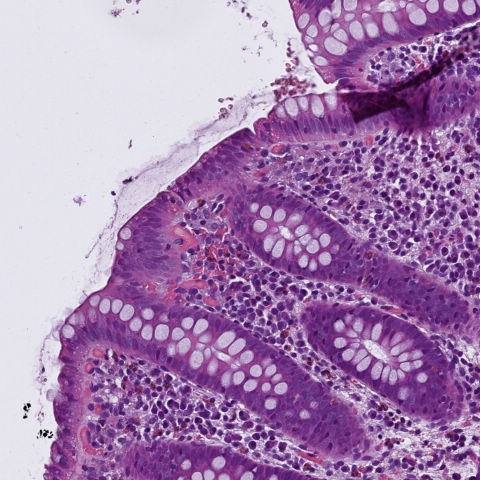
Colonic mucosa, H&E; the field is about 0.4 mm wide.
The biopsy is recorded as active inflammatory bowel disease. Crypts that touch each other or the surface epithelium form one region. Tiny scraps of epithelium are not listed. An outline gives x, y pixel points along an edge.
Epithelium:
479,0 288,0 311,63 334,87 279,100 251,127 206,152 121,228 106,285 58,328 57,431 43,479 70,479 77,471 86,360 98,348 146,359 240,402 328,457 357,460 369,450 355,410 296,362 236,323 167,295 183,275 176,221 203,197 226,194 229,224 269,265 304,279 353,285 479,346 479,316 456,292 354,238 300,197 245,175 250,161 277,143 379,131 421,134 479,109 476,80 454,78 403,97 365,82 367,61 376,51 474,22
303,310 310,344 404,412 443,425 462,414 462,383 440,349 411,324 361,306
123,458 126,472 138,479 324,479 267,466 221,446 196,442 147,442 136,445
Epithelium makes up about 50% of the tissue, in 3 regions, 2 cut by the border.